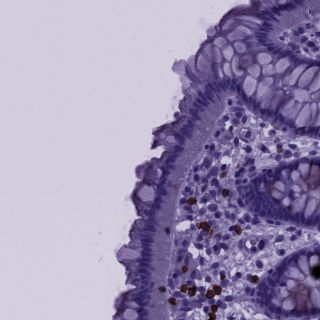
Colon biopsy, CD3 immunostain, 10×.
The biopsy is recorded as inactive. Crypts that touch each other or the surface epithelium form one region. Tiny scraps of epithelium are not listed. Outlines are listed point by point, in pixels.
Epithelium:
(319, 0) (237, 5) (181, 64) (177, 109) (152, 133) (156, 154) (135, 170) (135, 218) (116, 254) (126, 287) (113, 319) (170, 319) (166, 283) (179, 198) (231, 100) (290, 136) (319, 141) (319, 59) (282, 40) (287, 30) (319, 17)
(319, 157) (300, 158) (262, 170) (238, 189) (242, 204) (262, 219) (319, 231)
(319, 244) (285, 257) (269, 271) (251, 298) (258, 311) (276, 319) (319, 317)
Epithelium makes up about 60% of the tissue, in 3 regions, 3 cut by the border.